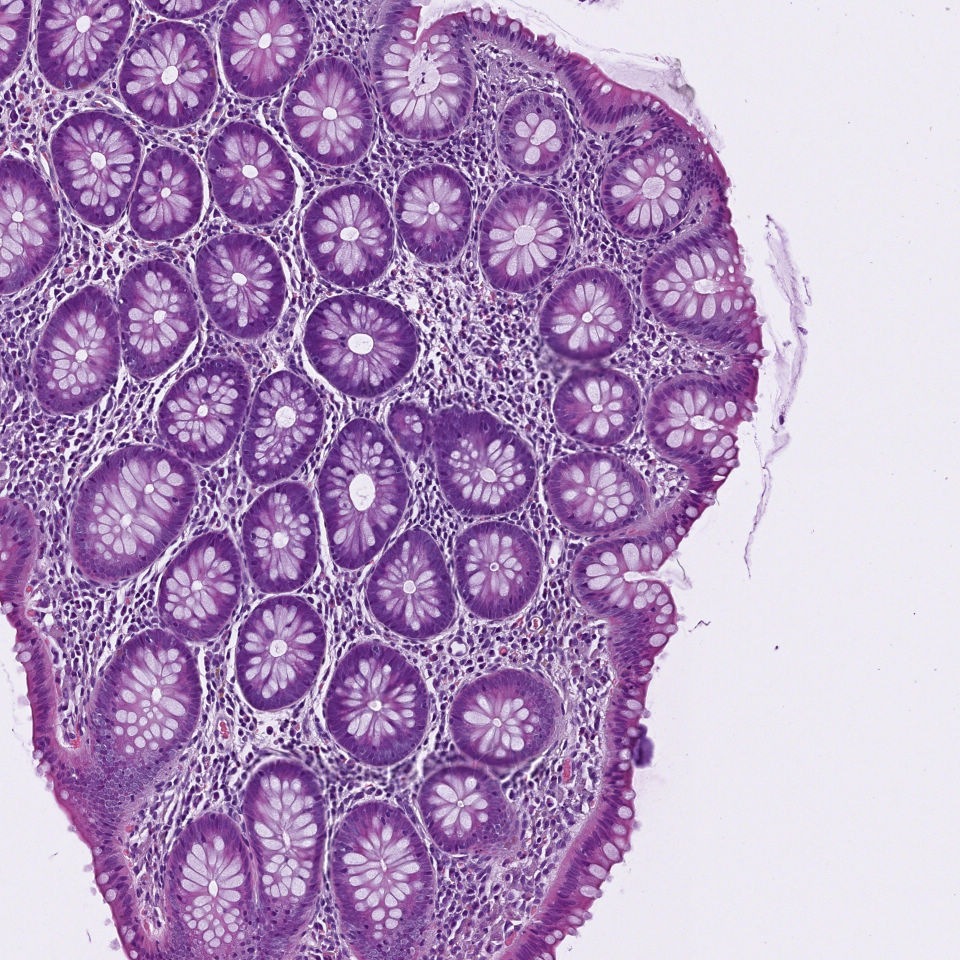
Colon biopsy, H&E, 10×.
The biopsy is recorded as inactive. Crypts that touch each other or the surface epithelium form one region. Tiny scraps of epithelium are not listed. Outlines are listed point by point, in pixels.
Epithelium:
33,0 0,0 0,83 12,75 25,53
43,0 37,25 43,74 66,92 92,85 116,61 129,33 130,0
57,129 51,152 59,181 88,223 111,226 129,203 138,235 159,242 186,233 199,220 204,185 186,154 162,147 144,159 132,128 101,110 78,113
221,0 142,0 171,20 151,27 125,56 119,88 137,116 176,129 207,110 218,87 212,52 197,30 178,20 197,17
231,123 214,137 206,156 217,202 229,217 250,226 275,221 295,199 293,168 269,133 255,125
239,0 219,34 225,76 243,95 269,96 292,79 313,40 309,20 297,0
326,57 295,83 285,100 284,122 296,146 308,156 341,166 368,150 375,127 374,109 352,67
387,0 372,45 371,71 386,120 405,137 435,141 464,124 477,82 474,45 492,42 552,73 589,127 622,128 628,135 605,175 601,200 610,222 625,235 640,239 666,232 694,203 704,205 700,222 654,257 643,278 645,300 665,325 727,357 726,368 716,375 686,376 661,386 648,406 648,435 686,473 684,491 644,525 652,508 640,474 616,456 571,454 546,480 553,510 574,531 597,537 632,529 627,537 589,545 572,574 581,605 607,624 608,654 617,678 604,720 606,758 598,801 539,912 497,959 556,959 556,948 565,937 574,936 592,918 589,909 602,896 602,884 632,846 637,825 634,770 644,767 654,750 640,720 655,658 676,633 679,619 670,588 648,575 674,555 739,465 736,434 757,405 766,354 731,224 730,179 694,125 659,97 614,81 588,59 559,46 553,34 536,35 504,10 472,7 420,30 424,0
531,91 512,102 501,116 497,146 505,163 530,174 545,174 559,168 567,159 573,133 561,102 542,92
14,158 0,162 0,294 22,290 38,278 61,240 59,207 28,162
227,234 199,251 196,278 208,312 219,327 249,340 278,321 287,282 269,243 252,234
364,184 325,192 304,218 303,239 311,261 322,276 346,288 360,287 382,276 395,250 385,203
424,165 409,172 399,186 395,217 412,254 428,264 445,264 468,241 473,201 459,173 447,166
531,185 501,191 481,223 479,262 490,283 501,290 523,293 551,276 574,232 560,198
175,268 144,261 124,278 116,302 90,284 58,308 33,360 35,394 47,409 72,414 96,405 116,384 122,361 135,376 150,379 183,357 199,318 193,293
230,358 211,359 188,372 169,390 157,413 166,440 201,464 225,455 243,424 251,382 241,363
288,370 276,372 261,384 250,412 241,463 257,484 270,484 294,473 323,431 321,400 305,380
329,298 307,321 304,346 311,364 344,394 369,399 385,393 417,360 414,324 399,307 377,297
598,267 572,274 540,314 542,337 563,358 596,362 629,339 634,324 630,294 617,276
582,369 572,374 556,394 553,412 557,424 564,433 582,442 602,447 617,444 632,433 638,422 639,389 619,371
0,498 0,608 25,672 32,757 89,849 87,867 127,958 289,959 322,885 325,799 302,765 272,761 251,778 242,806 251,851 222,814 187,826 168,860 159,935 143,927 123,853 134,811 197,727 203,688 185,641 214,637 239,602 243,570 232,540 205,534 167,566 157,608 172,632 148,630 116,653 88,706 86,744 72,751 58,738 53,668 27,612 37,527 26,507
166,450 131,445 105,458 81,487 70,540 73,558 90,578 112,583 140,574 178,537 197,483 190,467
299,483 269,489 243,518 241,540 250,575 260,589 275,594 240,628 235,649 238,684 246,700 263,712 301,699 315,684 326,656 327,637 320,617 302,599 285,595 304,585 318,562 320,519 312,495
366,419 356,419 339,433 317,481 329,552 338,565 350,570 368,564 400,523 411,493 393,444; excluding 358,474 367,474 371,478 375,489 374,499 371,505 365,510 359,510 354,505 350,495 350,484
393,406 387,424 400,448 415,457 433,449 441,488 460,512 501,515 526,500 537,467 528,444 508,425 460,407 432,414 414,402
408,530 381,558 369,580 366,600 380,623 402,636 423,640 450,626 456,603 437,544 422,530
490,521 470,527 459,537 455,574 468,609 498,622 529,603 542,580 543,559 526,532 515,525
370,641 354,648 337,667 324,716 341,746 361,762 380,768 403,760 420,744 429,725 431,699 417,669 393,648
423,784 418,798 421,817 429,835 444,850 454,854 497,853 512,849 518,842 520,822 516,812 482,769 446,767
531,673 504,669 461,690 449,725 463,753 508,769 539,755 553,740 562,701 551,684
370,801 351,812 333,842 340,929 358,959 415,959 430,928 435,871 403,813
Epithelium makes up about 60% of the tissue, in 31 regions, 8 cut by the border.